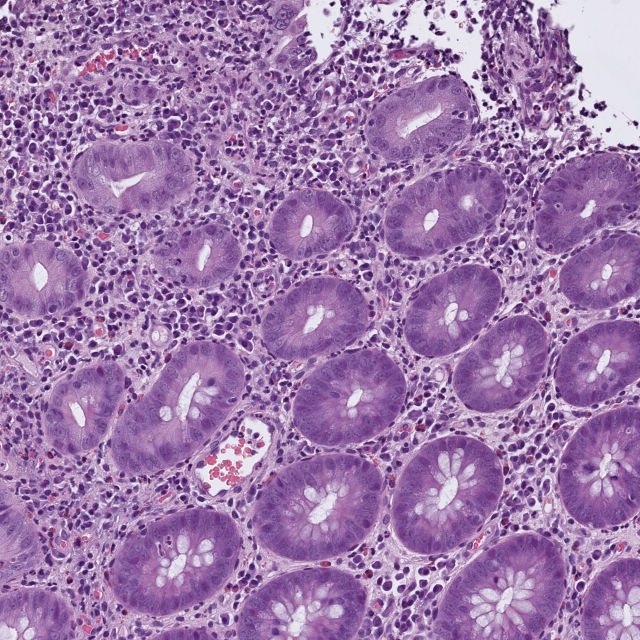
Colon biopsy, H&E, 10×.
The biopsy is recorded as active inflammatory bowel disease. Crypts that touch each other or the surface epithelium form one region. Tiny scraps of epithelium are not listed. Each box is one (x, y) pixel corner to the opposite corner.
Epithelium:
(273, 0) to (318, 69)
(367, 75) to (472, 162)
(0, 241) to (89, 317)
(71, 140) to (194, 215)
(154, 225) to (241, 288)
(270, 189) to (353, 260)
(385, 163) to (506, 258)
(536, 154) to (639, 254)
(560, 233) to (639, 311)
(44, 363) to (129, 455)
(110, 342) to (245, 475)
(261, 277) to (368, 361)
(293, 349) to (407, 446)
(405, 265) to (502, 358)
(454, 316) to (549, 414)
(556, 320) to (639, 407)
(0, 481) to (40, 583)
(109, 509) to (243, 617)
(253, 455) to (385, 563)
(392, 436) to (503, 555)
(557, 407) to (639, 529)
(0, 588) to (74, 639)
(149, 627) to (216, 639)
(237, 568) to (368, 639)
(434, 533) to (567, 639)
(582, 558) to (639, 639)
Epithelium makes up about 40% of the tissue, in 26 regions, 12 cut by the border.